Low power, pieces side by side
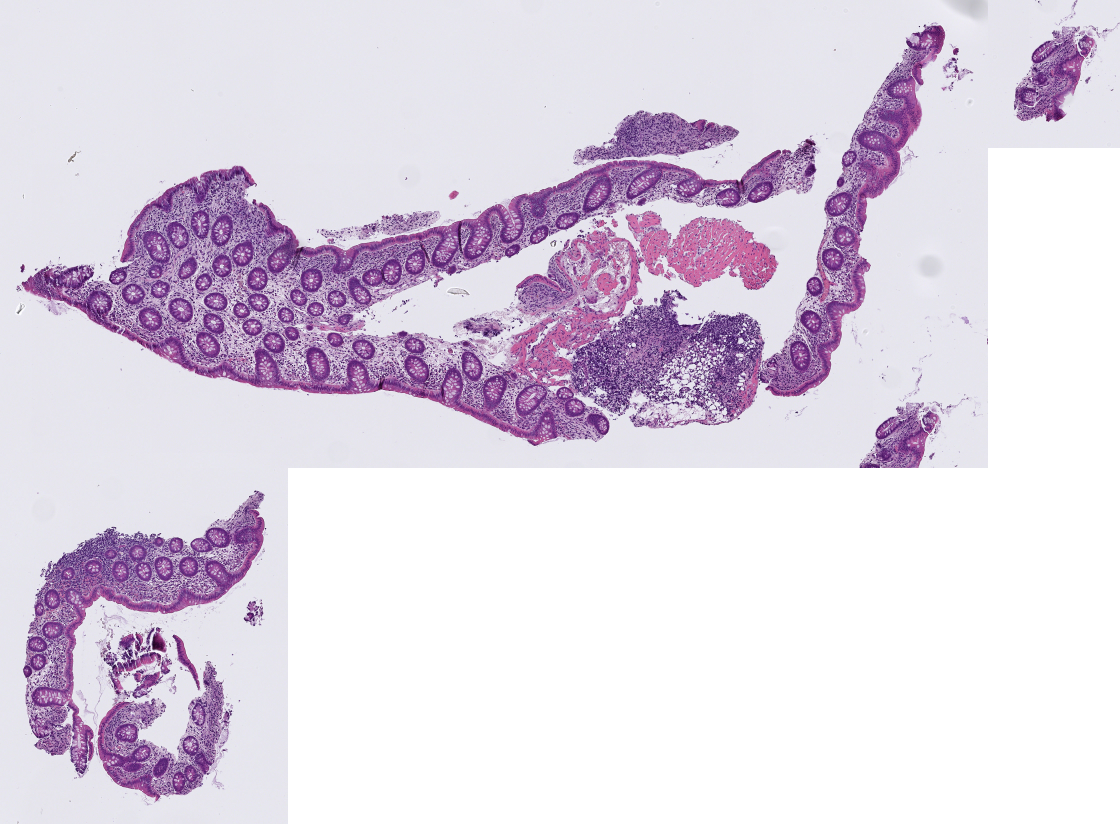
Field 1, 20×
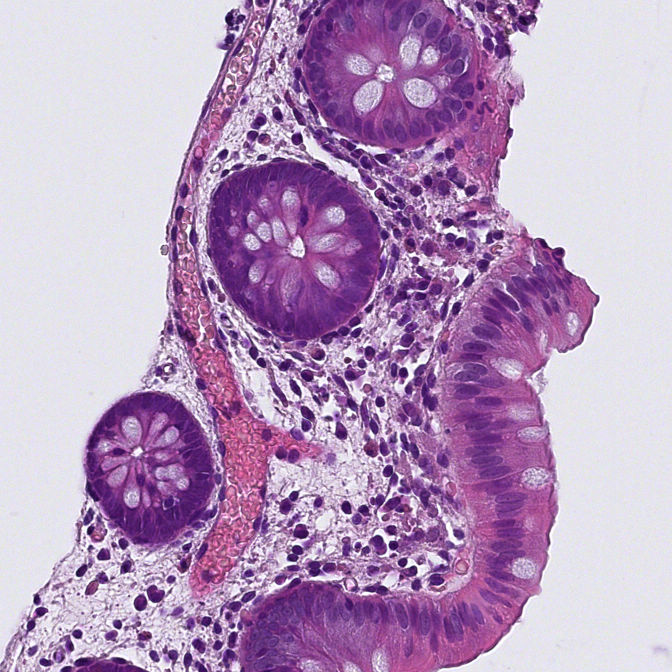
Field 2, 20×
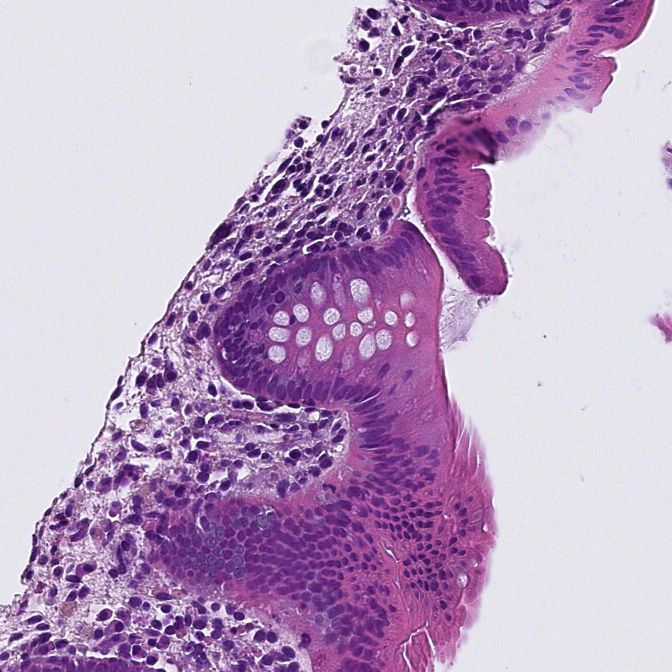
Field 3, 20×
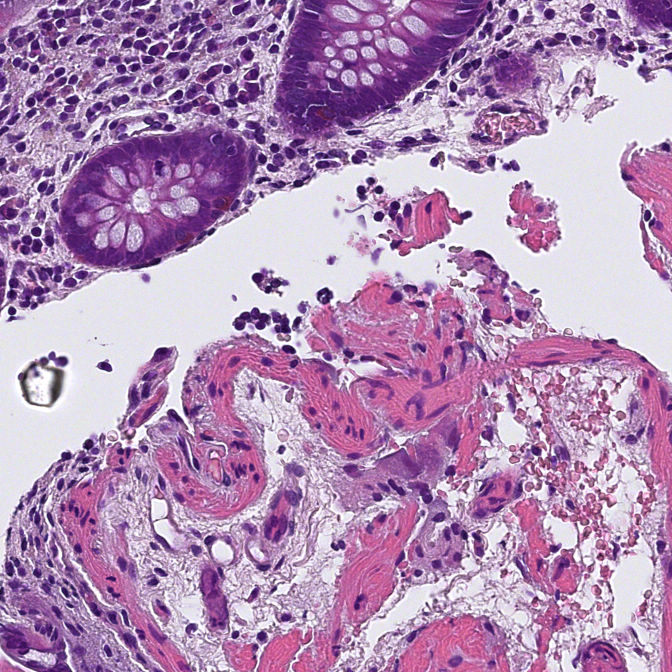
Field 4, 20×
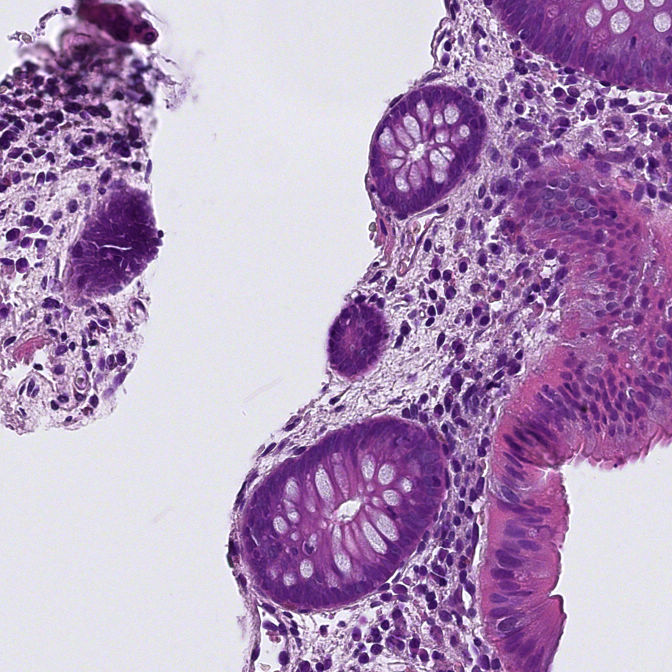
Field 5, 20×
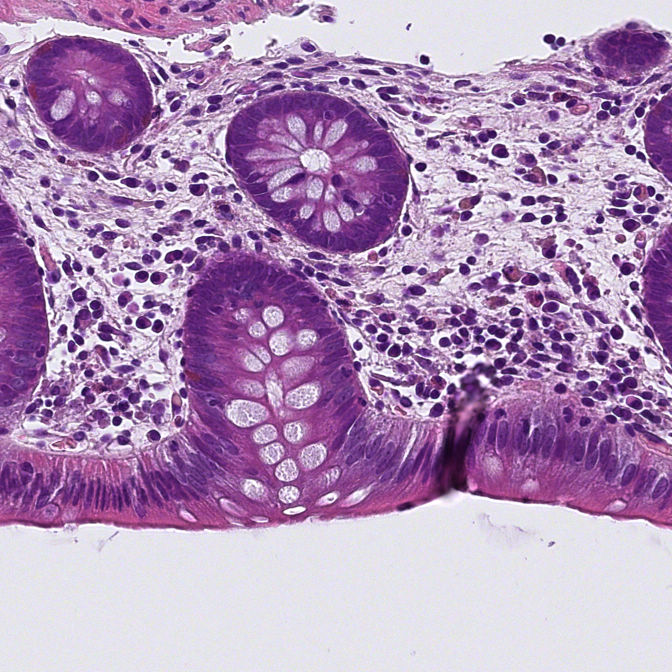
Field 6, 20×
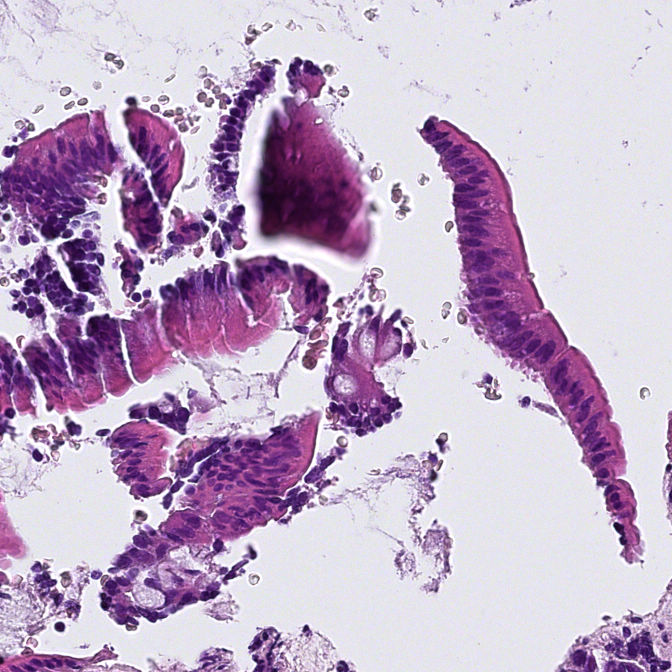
Endoscopic colon biopsy, H&E.
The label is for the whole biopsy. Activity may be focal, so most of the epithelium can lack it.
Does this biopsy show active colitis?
Colonic mucosa without active inflammation.